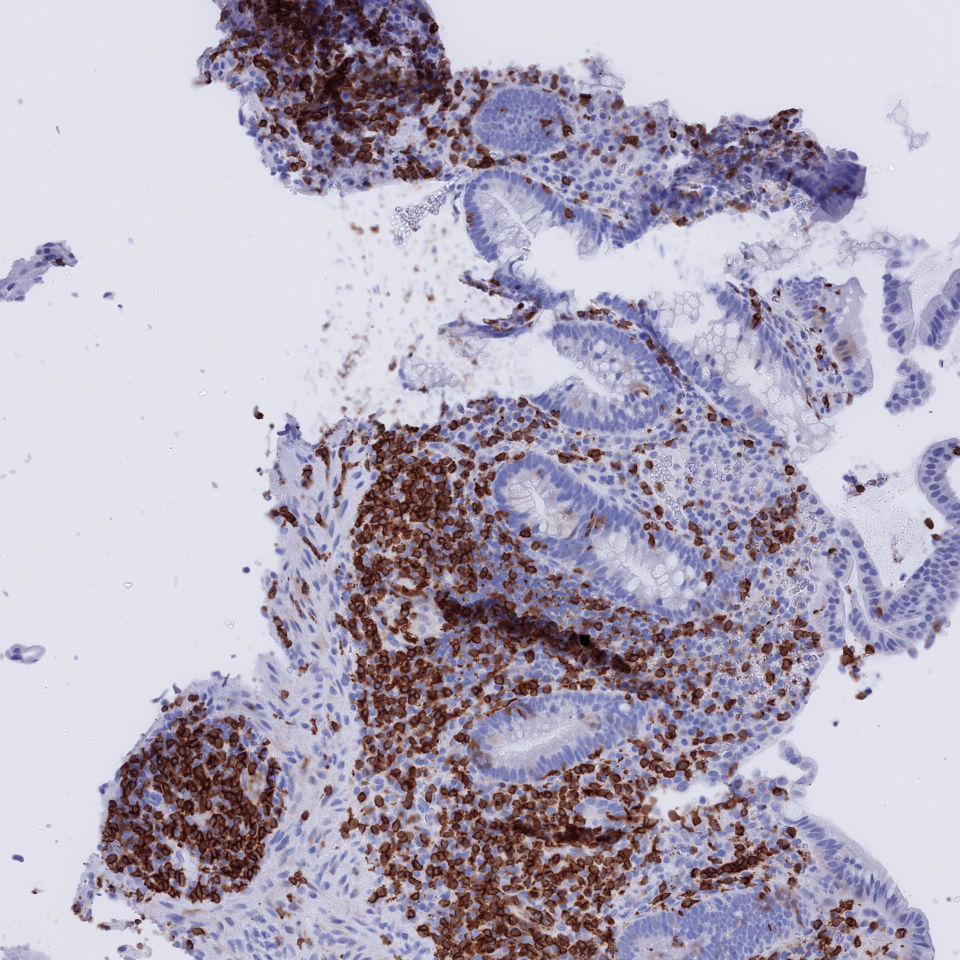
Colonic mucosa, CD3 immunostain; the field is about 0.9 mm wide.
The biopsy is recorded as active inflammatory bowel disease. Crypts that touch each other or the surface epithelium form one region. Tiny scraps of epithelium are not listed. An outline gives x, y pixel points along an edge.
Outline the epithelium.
(481, 106) (474, 131) (482, 145) (496, 152) (545, 155) (571, 133) (569, 110) (544, 90) (508, 87)
(462, 208) (465, 230) (478, 257) (495, 264) (492, 285) (544, 312) (568, 303) (571, 296) (557, 291) (535, 272) (529, 274) (523, 269) (531, 253) (530, 234) (543, 228) (562, 229) (577, 242) (580, 257) (594, 257) (602, 247) (623, 249) (654, 228) (670, 223) (689, 227) (701, 217) (699, 210) (707, 202) (696, 189) (651, 186) (636, 195) (622, 216) (615, 219) (567, 202) (524, 173) (495, 167) (481, 171) (467, 183)
(794, 254) (775, 240) (744, 243) (735, 256) (726, 256) (722, 260) (722, 270) (748, 288) (753, 288) (758, 281) (758, 269) (770, 272) (778, 266) (787, 265) (793, 260)
(844, 153) (834, 156) (815, 175) (793, 174) (788, 180) (791, 189) (805, 197) (810, 219) (815, 224) (843, 220) (863, 196) (867, 170)
(841, 229) (842, 238) (836, 247) (838, 257) (834, 260) (838, 267) (853, 265) (861, 253) (878, 254) (884, 259) (882, 328) (890, 347) (907, 357) (896, 369) (899, 379) (885, 407) (896, 414) (914, 409) (929, 399) (932, 382) (906, 356) (918, 347) (941, 349) (949, 341) (959, 322) (959, 268) (917, 315) (913, 281) (902, 272) (911, 266) (910, 256) (925, 250) (927, 243) (915, 237) (907, 243) (904, 237) (898, 238) (887, 230) (877, 230) (866, 240) (858, 240)
(400, 360) (397, 377) (402, 388) (408, 392) (426, 396) (435, 393) (444, 399) (449, 390) (463, 391) (467, 387) (466, 382) (442, 361) (429, 362) (413, 353) (408, 353)
(822, 439) (816, 427) (823, 407) (800, 365) (748, 301) (713, 282) (700, 292) (677, 293) (670, 303) (598, 294) (598, 305) (633, 323) (652, 342) (605, 323) (556, 322) (543, 337) (605, 393) (571, 374) (527, 396) (568, 429) (630, 435) (674, 412) (675, 367) (782, 456) (811, 449); excluding (711, 298) (714, 306) (720, 312) (721, 317) (717, 320) (712, 319) (708, 323) (709, 328) (707, 333) (697, 333) (693, 337) (683, 341) (679, 341) (671, 335) (670, 330) (676, 324) (679, 324) (682, 318) (690, 325) (695, 324) (700, 318) (700, 308) (704, 305) (702, 297) (704, 295)
(794, 275) (784, 283) (783, 297) (809, 330) (825, 338) (852, 403) (874, 386) (872, 356) (861, 319) (866, 292) (856, 276) (835, 283) (820, 274)
(498, 470) (492, 495) (506, 525) (633, 610) (669, 624) (708, 619) (745, 600) (758, 578) (753, 567) (694, 546) (542, 453) (520, 453)
(957, 437) (929, 445) (916, 467) (916, 486) (944, 527) (902, 587) (884, 583) (867, 539) (851, 519) (837, 525) (838, 537) (825, 555) (828, 575) (813, 611) (827, 651) (847, 648) (851, 635) (870, 656) (911, 658) (919, 643) (930, 649) (950, 623) (959, 602) (959, 496) (948, 474) (959, 459)
(651, 707) (631, 694) (547, 691) (483, 714) (467, 751) (477, 771) (493, 782) (540, 784) (636, 737)
(936, 948) (926, 914) (909, 904) (882, 863) (841, 828) (802, 807) (818, 764) (784, 741) (779, 756) (803, 773) (796, 779) (764, 776) (755, 788) (776, 819) (809, 844) (814, 869) (796, 886) (730, 893) (647, 914) (623, 929) (612, 954) (615, 959) (749, 959) (807, 932) (836, 906) (857, 904) (876, 908) (894, 927) (902, 943) (900, 959) (935, 959)
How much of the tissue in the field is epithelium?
About 25%.